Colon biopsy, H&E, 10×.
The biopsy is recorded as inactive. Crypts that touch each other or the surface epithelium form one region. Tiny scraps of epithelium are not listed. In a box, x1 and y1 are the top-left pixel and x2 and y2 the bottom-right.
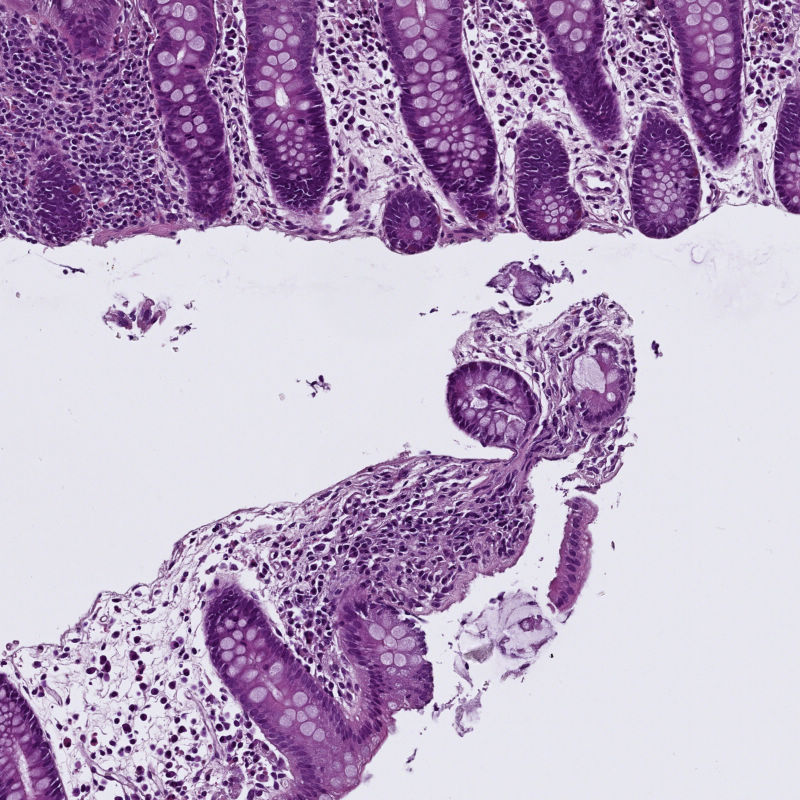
Epithelium:
x1=0 y1=0 x2=126 y2=60
x1=137 y1=0 x2=234 y2=222
x1=242 y1=0 x2=334 y2=218
x1=377 y1=0 x2=499 y2=226
x1=515 y1=123 x2=584 y2=242
x1=530 y1=0 x2=622 y2=147
x1=629 y1=110 x2=703 y2=240
x1=658 y1=0 x2=744 y2=168
x1=773 y1=83 x2=799 y2=215
x1=32 y1=148 x2=81 y2=240
x1=382 y1=188 x2=441 y2=255
x1=446 y1=361 x2=539 y2=451
x1=485 y1=261 x2=557 y2=307
x1=566 y1=337 x2=632 y2=426
x1=547 y1=496 x2=598 y2=612
x1=203 y1=578 x2=435 y2=799
x1=0 y1=672 x2=68 y2=799
Epithelium makes up about 40% of the tissue, in 17 regions, 9 cut by the border.